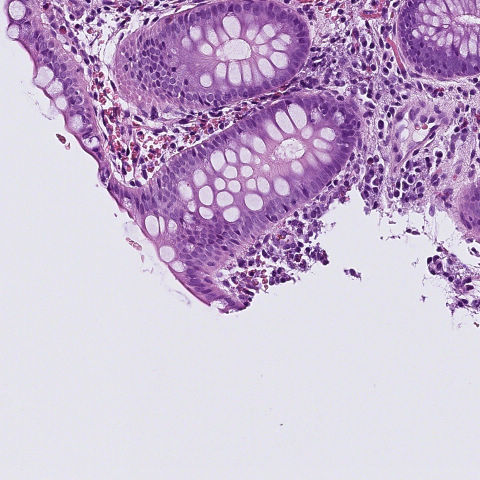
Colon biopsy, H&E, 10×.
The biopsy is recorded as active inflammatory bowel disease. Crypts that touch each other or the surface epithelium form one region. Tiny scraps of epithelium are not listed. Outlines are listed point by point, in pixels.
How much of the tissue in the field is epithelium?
About 50%.
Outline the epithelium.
(7, 0) (7, 36) (29, 55) (35, 74) (51, 73) (39, 87) (79, 143) (96, 144) (97, 175) (111, 198) (193, 296) (209, 307) (218, 302) (223, 313) (238, 310) (217, 274) (343, 169) (363, 126) (356, 104) (319, 94) (290, 96) (174, 156) (146, 184) (129, 187) (106, 157) (81, 66) (39, 17) (48, 0)
(310, 30) (274, 1) (221, 0) (134, 31) (115, 50) (112, 71) (122, 96) (140, 108) (223, 108) (286, 84) (307, 57); excluding (217, 52) (222, 50) (224, 46) (231, 41) (243, 41) (248, 45) (250, 55) (240, 59) (230, 59) (225, 55) (218, 56)
(407, 0) (398, 15) (397, 29) (408, 62) (440, 81) (479, 74) (479, 0)
(479, 179) (463, 190) (455, 212) (456, 219) (479, 237)